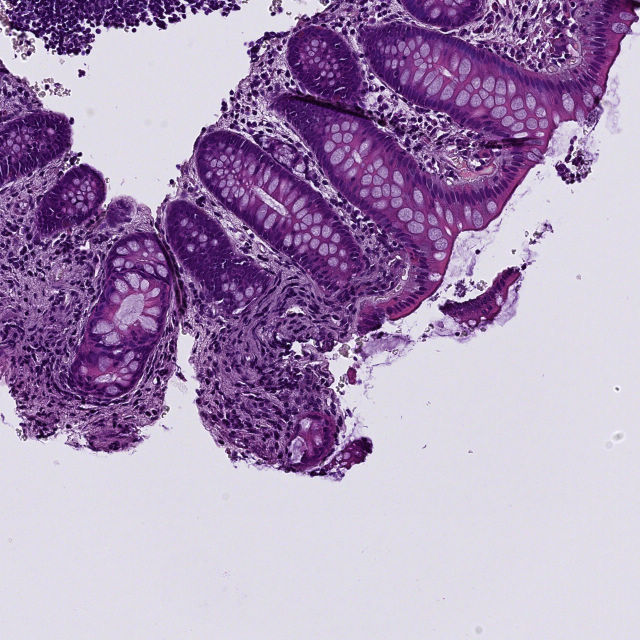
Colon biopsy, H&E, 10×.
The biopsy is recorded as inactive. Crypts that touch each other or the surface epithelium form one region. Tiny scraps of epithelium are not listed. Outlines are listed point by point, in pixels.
Epithelium makes up about 45% of the tissue, in 11 regions, 3 cut by the border.
Epithelium:
(63, 115) (36, 111) (0, 130) (0, 188) (60, 158) (70, 148) (73, 134)
(639, 0) (594, 0) (578, 19) (575, 64) (556, 73) (529, 71) (414, 25) (391, 23) (361, 32) (364, 53) (382, 81) (411, 103) (500, 142) (493, 170) (464, 183) (426, 172) (359, 107) (361, 69) (339, 34) (309, 27) (291, 38) (289, 67) (318, 98) (284, 93) (273, 97) (270, 107) (307, 144) (335, 189) (402, 245) (409, 263) (396, 293) (362, 308) (359, 335) (416, 311) (443, 284) (459, 236) (481, 231) (499, 217) (530, 171) (544, 162) (565, 122) (595, 113) (621, 42) (638, 19)
(399, 0) (420, 21) (450, 29) (471, 23) (482, 6) (482, 0)
(100, 173) (88, 165) (81, 165) (65, 175) (43, 197) (34, 216) (34, 227) (42, 237) (47, 238) (80, 226) (99, 214) (107, 196) (107, 187)
(152, 231) (136, 231) (112, 247) (102, 292) (69, 369) (74, 384) (99, 400) (136, 387) (165, 328) (176, 268)
(130, 199) (117, 198) (109, 205) (106, 212) (106, 219) (111, 225) (120, 227) (130, 223) (133, 220) (135, 205)
(172, 204) (166, 215) (167, 238) (191, 277) (227, 315) (248, 315) (262, 307) (273, 290) (266, 271) (241, 254) (219, 223) (187, 201)
(203, 138) (197, 173) (217, 201) (301, 267) (325, 296) (339, 303) (350, 298) (365, 260) (323, 197) (240, 134) (219, 130)
(520, 271) (509, 268) (483, 294) (463, 302) (448, 302) (442, 307) (442, 312) (472, 330) (492, 323) (508, 304) (510, 295) (517, 291)
(321, 409) (305, 410) (297, 417) (291, 436) (292, 450) (286, 457) (289, 465) (296, 469) (316, 465) (333, 449) (338, 432) (333, 419)
(373, 445) (366, 437) (350, 441) (333, 458) (334, 462) (342, 468) (350, 469) (353, 465) (365, 461) (366, 457) (372, 452)